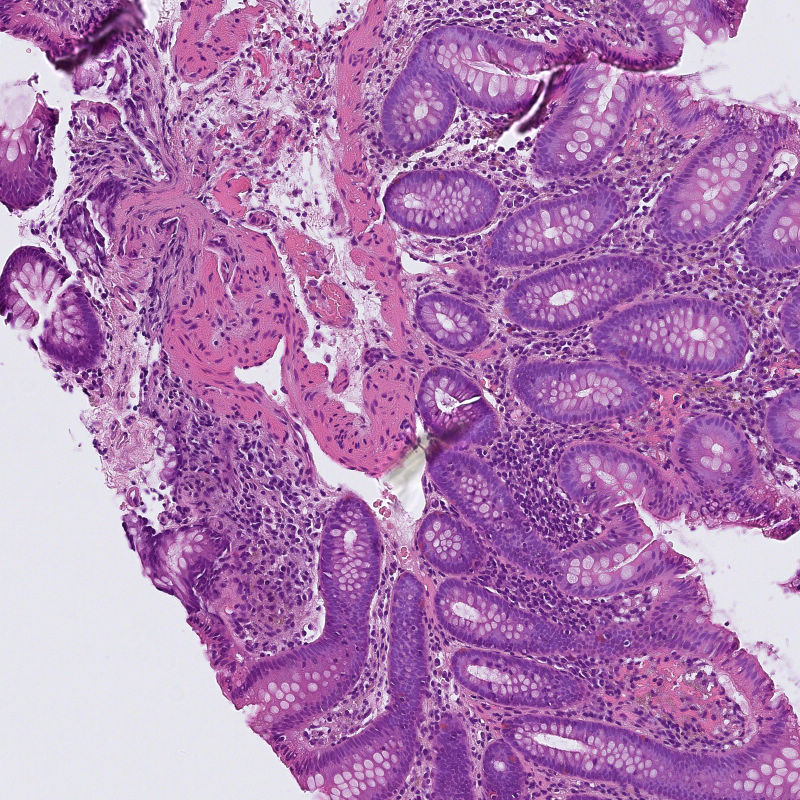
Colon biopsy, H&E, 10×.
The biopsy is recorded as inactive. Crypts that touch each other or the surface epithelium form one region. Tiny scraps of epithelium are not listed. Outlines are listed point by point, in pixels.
Epithelium makes up about 45% of the tissue, in 18 regions, 9 cut by the border.
Epithelium:
(43, 103) (20, 125) (0, 123) (0, 201) (13, 210) (36, 205) (51, 179) (59, 115)
(0, 0) (0, 31) (37, 46) (66, 74) (75, 90) (106, 86) (114, 93) (127, 83) (126, 57) (111, 41) (75, 37) (64, 28) (54, 27) (33, 15) (26, 0)
(70, 106) (69, 125) (77, 133) (82, 131) (86, 134) (102, 126) (118, 126) (121, 122) (119, 112) (108, 102) (81, 99)
(383, 102) (385, 139) (413, 154) (444, 137) (459, 99) (493, 115) (524, 114) (539, 100) (556, 101) (530, 162) (546, 179) (597, 166) (644, 109) (676, 132) (708, 133) (657, 201) (654, 229) (669, 244) (697, 244) (724, 231) (776, 157) (794, 152) (796, 171) (755, 215) (745, 256) (767, 271) (799, 265) (799, 124) (756, 106) (697, 98) (684, 77) (661, 74) (679, 62) (686, 30) (708, 45) (735, 36) (748, 0) (616, 0) (645, 30) (643, 48) (610, 43) (588, 25) (571, 27) (553, 44) (468, 24) (438, 26) (415, 44)
(118, 178) (101, 182) (82, 203) (69, 210) (61, 223) (60, 238) (77, 267) (71, 283) (63, 286) (72, 274) (66, 266) (33, 246) (17, 250) (0, 277) (0, 313) (12, 326) (32, 330) (40, 317) (15, 283) (31, 299) (41, 297) (45, 304) (56, 287) (63, 288) (55, 309) (43, 322) (39, 341) (50, 357) (73, 370) (94, 366) (104, 348) (105, 337) (85, 290) (85, 276) (106, 261) (106, 245) (115, 241) (130, 189)
(383, 197) (385, 211) (395, 223) (420, 235) (440, 238) (483, 229) (495, 217) (501, 203) (491, 181) (467, 169) (403, 173) (389, 185)
(626, 203) (619, 193) (601, 186) (535, 201) (498, 227) (484, 255) (493, 266) (522, 268) (579, 253) (624, 215)
(662, 271) (653, 261) (634, 254) (569, 263) (518, 282) (504, 300) (504, 311) (523, 327) (564, 332) (657, 285)
(416, 303) (414, 320) (426, 337) (454, 353) (470, 353) (486, 340) (490, 330) (487, 319) (460, 298) (436, 292)
(430, 370) (416, 397) (433, 437) (427, 470) (440, 493) (505, 560) (587, 600) (645, 586) (659, 590) (650, 612) (636, 621) (594, 622) (577, 633) (472, 582) (448, 579) (434, 593) (432, 605) (440, 625) (471, 645) (450, 660) (458, 684) (499, 706) (556, 710) (578, 703) (585, 693) (582, 684) (514, 653) (613, 661) (678, 652) (687, 655) (691, 673) (707, 665) (724, 674) (758, 724) (748, 742) (712, 753) (675, 750) (600, 722) (516, 716) (484, 754) (488, 799) (524, 799) (524, 761) (660, 799) (799, 799) (799, 724) (791, 704) (756, 656) (740, 646) (738, 636) (713, 620) (712, 602) (693, 563) (656, 537) (639, 514) (641, 508) (665, 523) (683, 519) (691, 526) (757, 528) (780, 540) (796, 533) (799, 501) (765, 479) (739, 427) (720, 415) (696, 416) (679, 431) (673, 447) (678, 474) (665, 474) (647, 458) (612, 443) (571, 447) (558, 466) (560, 485) (583, 510) (606, 516) (606, 532) (562, 551) (538, 535) (492, 468) (451, 448) (483, 446) (496, 437) (499, 418) (481, 389) (456, 369); excluding (535, 736) (539, 734) (551, 735) (578, 742) (582, 748) (580, 750) (566, 750) (539, 743) (535, 740)
(511, 376) (515, 394) (530, 410) (561, 425) (632, 418) (652, 399) (638, 374) (605, 361) (537, 359) (519, 365)
(750, 336) (743, 319) (728, 305) (677, 296) (613, 314) (598, 326) (593, 343) (606, 356) (646, 367) (724, 375) (743, 364)
(799, 286) (785, 302) (780, 316) (786, 340) (799, 352)
(128, 515) (126, 537) (151, 581) (181, 602) (222, 692) (237, 707) (256, 708) (252, 730) (300, 787) (326, 799) (394, 799) (420, 743) (430, 681) (426, 589) (418, 575) (407, 571) (393, 586) (384, 711) (340, 745) (310, 748) (300, 739) (348, 694) (368, 657) (383, 540) (366, 502) (354, 494) (340, 498) (324, 524) (318, 565) (322, 634) (269, 658) (246, 652) (227, 625) (228, 597) (215, 563) (229, 541) (216, 523) (204, 517) (158, 532) (142, 515)
(164, 423) (155, 438) (156, 452) (162, 459) (160, 475) (171, 485) (182, 475) (186, 458) (182, 433) (173, 424)
(422, 521) (415, 541) (421, 555) (431, 565) (452, 575) (465, 574) (480, 566) (486, 555) (485, 550) (464, 522) (439, 511) (431, 513)
(781, 393) (771, 403) (766, 417) (766, 434) (781, 452) (799, 460) (799, 384)
(448, 715) (435, 729) (430, 799) (477, 799) (469, 736) (461, 721)